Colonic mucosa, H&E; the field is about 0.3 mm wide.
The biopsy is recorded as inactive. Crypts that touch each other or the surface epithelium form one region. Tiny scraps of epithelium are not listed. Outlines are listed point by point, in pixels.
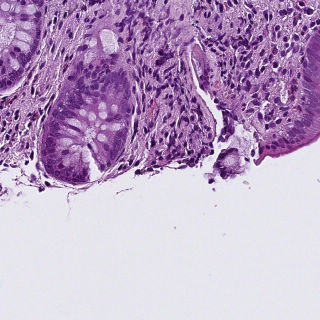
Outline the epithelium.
44,0 0,0 0,92 11,89 23,78 39,52 45,24
109,15 101,17 82,38 39,145 47,173 74,186 106,174 125,147 135,106 125,64 126,33
195,46 192,51 191,63 196,73 199,87 207,91 211,85 211,67 203,50 199,46
319,29 311,37 306,50 295,117 260,143 258,155 261,159 291,154 319,138
245,151 243,150 240,152 235,146 231,145 227,148 222,149 213,164 213,171 207,174 208,177 214,178 214,176 218,174 223,179 226,179 228,177 232,178 237,174 242,173 244,171 244,167 240,164 240,156 243,155 245,161 249,161 249,158
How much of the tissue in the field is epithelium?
About 35%.